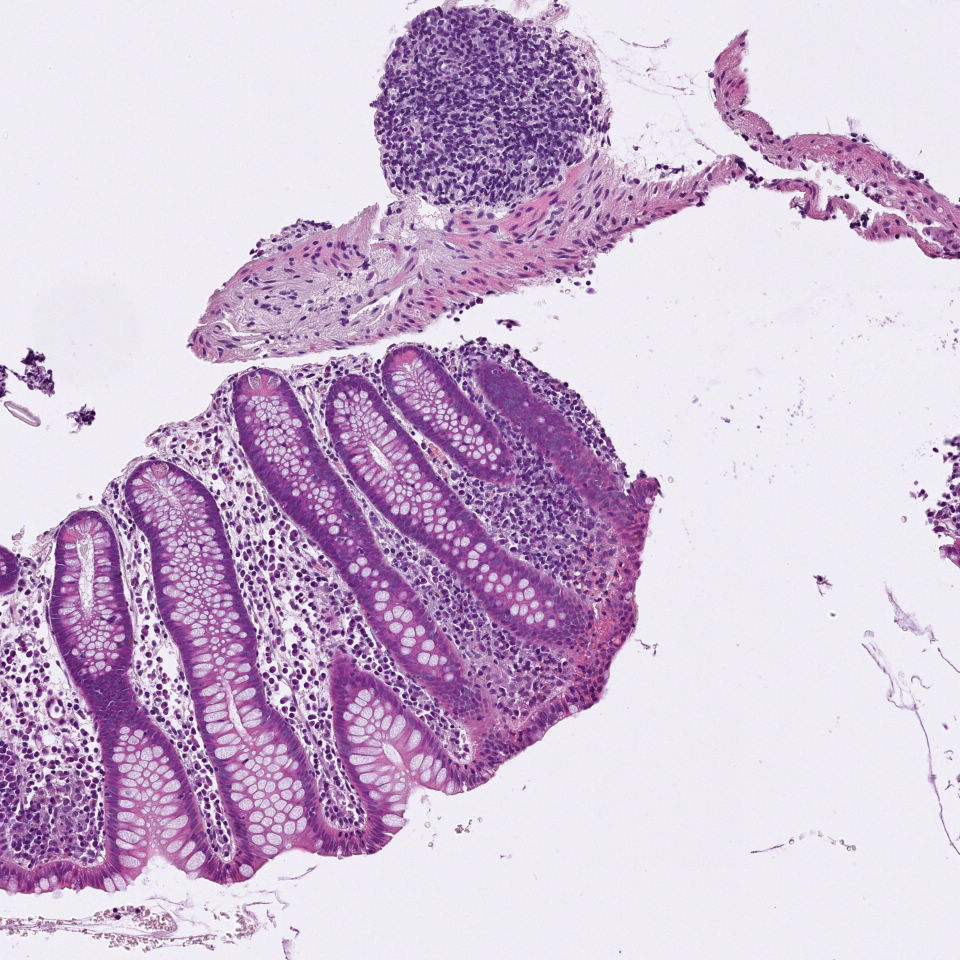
Colon biopsy, H&E, 10×.
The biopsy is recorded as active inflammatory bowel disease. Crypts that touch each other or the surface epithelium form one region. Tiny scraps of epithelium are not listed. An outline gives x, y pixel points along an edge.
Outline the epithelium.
(659, 480) (647, 477) (626, 485) (563, 416) (511, 371) (492, 362) (477, 369) (487, 399) (617, 532) (619, 564) (596, 610) (493, 540) (372, 384) (351, 376) (330, 389) (325, 419) (334, 448) (371, 503) (455, 573) (493, 619) (523, 639) (572, 657) (572, 686) (510, 729) (498, 721) (486, 691) (466, 675) (459, 654) (418, 595) (383, 557) (289, 383) (269, 368) (246, 372) (234, 383) (231, 403) (239, 441) (256, 477) (335, 564) (372, 631) (400, 666) (467, 730) (472, 754) (467, 761) (454, 760) (382, 682) (349, 658) (338, 657) (329, 687) (336, 746) (367, 819) (363, 829) (353, 832) (331, 827) (322, 815) (303, 745) (266, 699) (257, 633) (218, 506) (191, 474) (152, 459) (127, 479) (125, 501) (150, 544) (156, 602) (179, 649) (236, 851) (226, 861) (210, 847) (182, 762) (137, 699) (131, 678) (136, 636) (120, 546) (104, 515) (82, 509) (56, 534) (49, 620) (98, 730) (106, 775) (106, 856) (97, 866) (58, 861) (34, 869) (0, 859) (0, 889) (39, 895) (90, 887) (113, 893) (130, 885) (156, 855) (189, 876) (229, 886) (249, 880) (291, 850) (339, 859) (378, 852) (403, 828) (414, 788) (456, 795) (483, 785) (558, 722) (600, 700) (611, 662) (638, 620) (636, 582) (651, 510) (661, 493); excluding (86, 540) (90, 540) (92, 542) (92, 548) (93, 549) (93, 557) (92, 558) (93, 575) (91, 579) (91, 583) (92, 584) (92, 599) (90, 602) (91, 605) (88, 608) (85, 608) (84, 607) (84, 604) (82, 600) (81, 589) (80, 588) (80, 578) (82, 576) (82, 574) (84, 571) (83, 563) (80, 558) (80, 556) (81, 555) (84, 555) (89, 548) (85, 543)
(395, 348) (382, 380) (403, 416) (472, 475) (505, 482) (513, 459) (494, 426) (431, 354) (417, 345)
(0, 545) (0, 593) (15, 584) (19, 574) (19, 565) (14, 555)
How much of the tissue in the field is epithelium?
About 35%.